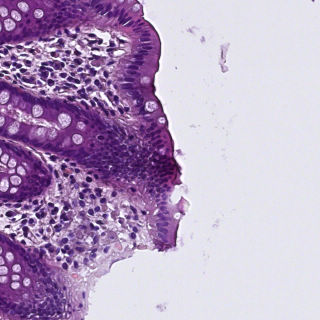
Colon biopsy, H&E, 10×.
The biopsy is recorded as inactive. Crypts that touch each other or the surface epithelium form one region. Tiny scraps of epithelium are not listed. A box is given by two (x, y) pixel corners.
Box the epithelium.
(0, 0)-(185, 252)
(0, 231)-(79, 319)
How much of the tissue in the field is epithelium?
About 60%.